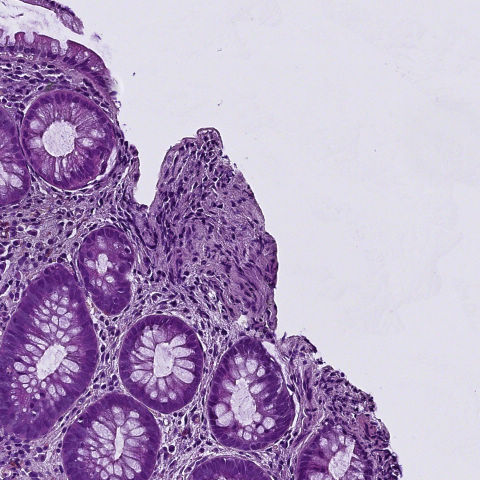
Colon biopsy, H&E, 10×.
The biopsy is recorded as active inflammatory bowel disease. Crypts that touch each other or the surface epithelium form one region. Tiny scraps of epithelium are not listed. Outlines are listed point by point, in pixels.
Epithelium:
(106, 113) (71, 91) (49, 92) (30, 107) (20, 132) (0, 106) (0, 207) (27, 195) (33, 173) (63, 190) (92, 180) (117, 141)
(0, 27) (0, 54) (55, 63) (88, 77) (102, 88) (110, 84) (111, 76) (102, 58) (79, 42) (68, 40) (63, 43) (35, 31) (11, 34) (6, 28)
(18, 0) (28, 4) (35, 4) (54, 12) (64, 24) (72, 30) (79, 31) (84, 27) (81, 20) (76, 18) (70, 10) (56, 0)
(105, 226) (85, 239) (77, 263) (95, 305) (104, 313) (114, 315) (131, 299) (130, 272) (136, 253) (127, 236) (112, 226)
(61, 266) (49, 267) (28, 287) (0, 349) (0, 425) (29, 440) (47, 434) (71, 408) (99, 359) (83, 291); excluding (61, 346) (64, 350) (58, 351) (55, 354) (56, 361) (58, 363) (57, 367) (54, 370) (47, 372) (43, 378) (40, 378) (38, 375) (38, 364) (45, 353) (54, 346)
(184, 321) (152, 315) (130, 329) (119, 371) (136, 398) (106, 395) (69, 428) (62, 444) (69, 479) (151, 477) (162, 434) (148, 408) (167, 414) (186, 406) (203, 376) (201, 343)
(247, 337) (224, 355) (216, 369) (207, 412) (221, 444) (256, 452) (289, 429) (296, 406) (278, 364) (258, 340)
(190, 478) (270, 479) (264, 471) (251, 461) (229, 456) (219, 456) (204, 461) (193, 471)
(298, 456) (297, 479) (373, 479) (375, 474) (364, 443) (342, 420) (324, 425)
Epithelium makes up about 45% of the tissue, in 9 regions, 7 cut by the border.